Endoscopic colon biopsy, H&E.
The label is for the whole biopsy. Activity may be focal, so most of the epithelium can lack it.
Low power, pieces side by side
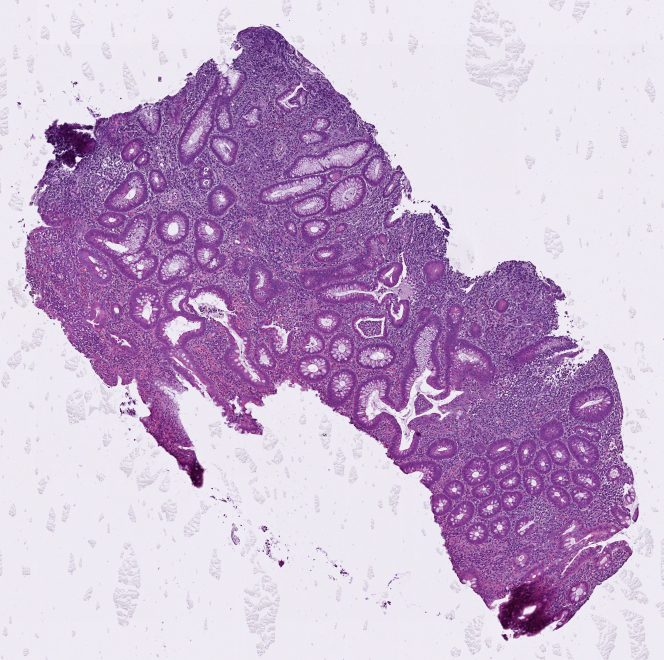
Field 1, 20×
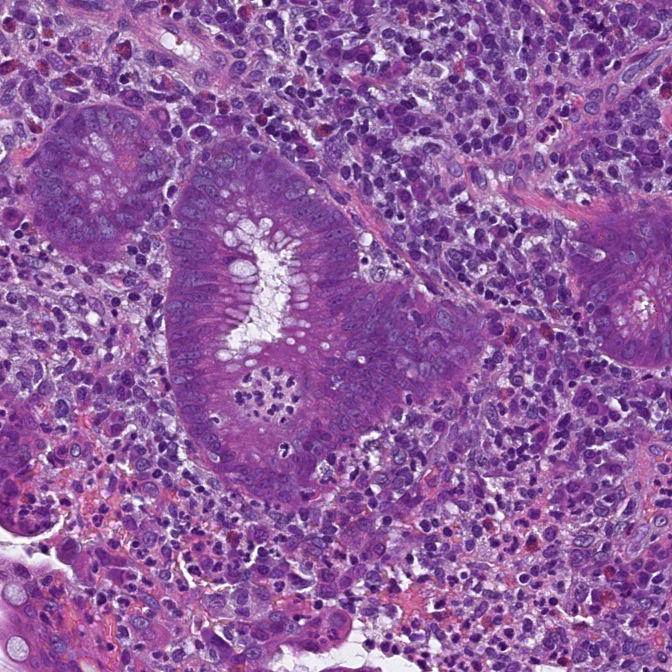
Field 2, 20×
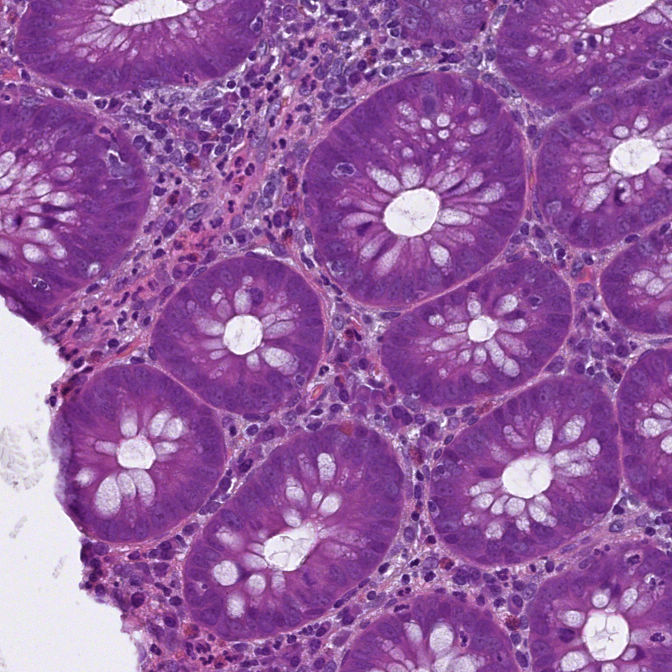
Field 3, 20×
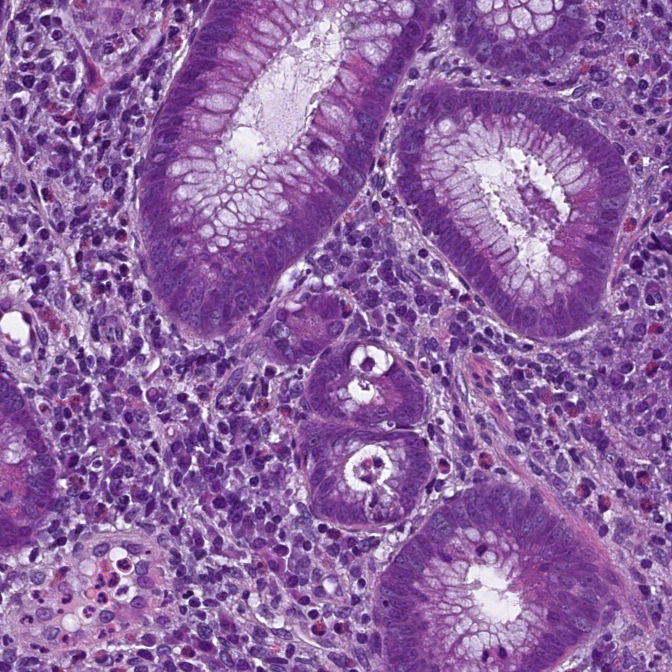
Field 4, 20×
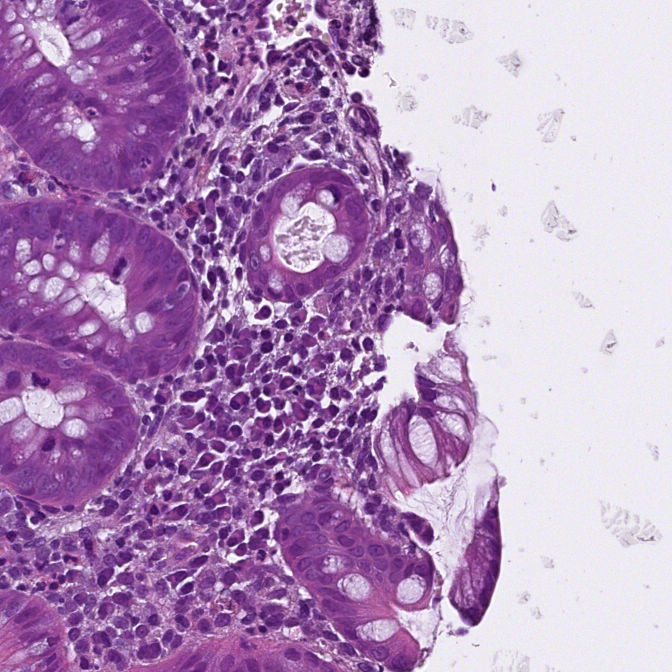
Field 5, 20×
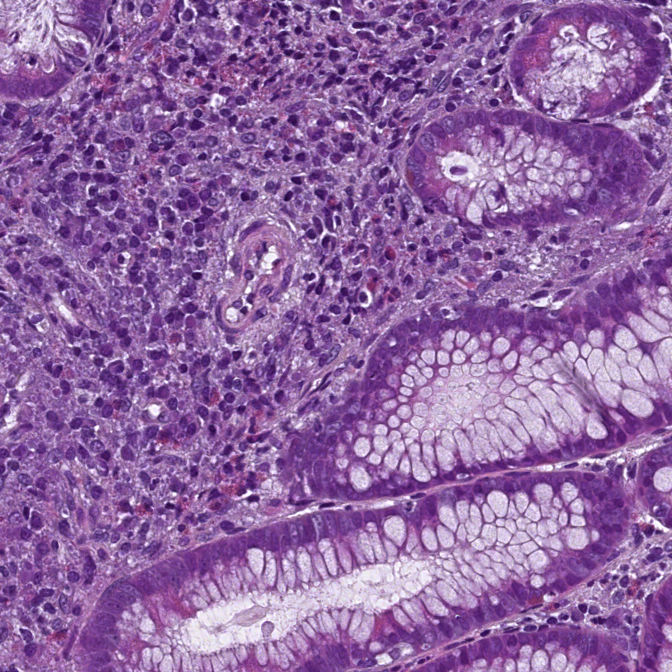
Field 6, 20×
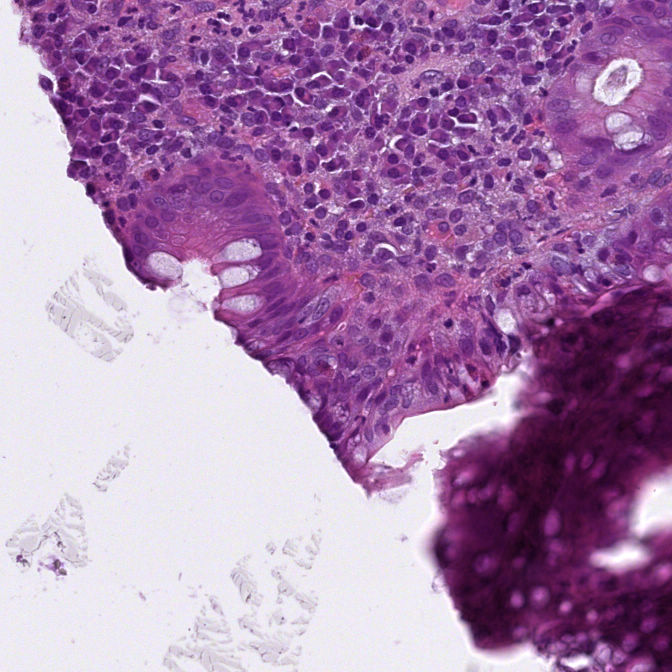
Colonic mucosa with active inflammation (intraepithelial neutrophils), in inflammatory bowel disease.